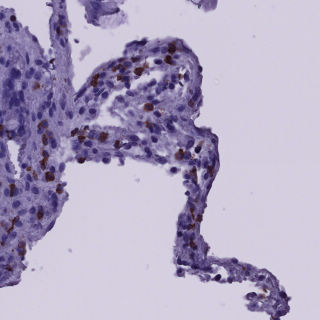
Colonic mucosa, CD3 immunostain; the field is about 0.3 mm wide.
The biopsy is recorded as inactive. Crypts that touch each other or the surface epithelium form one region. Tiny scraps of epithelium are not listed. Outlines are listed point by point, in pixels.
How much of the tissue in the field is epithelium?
Under 5%.
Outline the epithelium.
(80, 0) (85, 9) (87, 22) (96, 27) (106, 24) (121, 13) (120, 6) (123, 0)